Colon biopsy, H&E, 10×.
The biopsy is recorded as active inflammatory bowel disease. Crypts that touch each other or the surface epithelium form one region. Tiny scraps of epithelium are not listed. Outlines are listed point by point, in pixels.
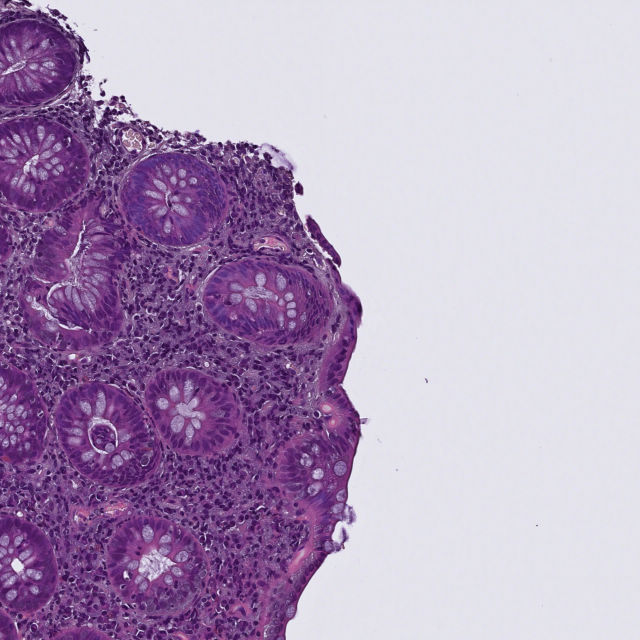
Epithelium:
0,125 0,194 23,209 45,212 78,193 91,169 82,143 44,116
61,30 35,20 0,28 0,107 36,105 57,96 72,81 78,61
211,166 189,154 161,153 129,173 120,194 123,215 103,193 68,204 42,235 18,295 26,328 67,353 110,343 125,320 121,280 131,248 122,219 159,244 197,244 229,207 228,190
310,217 306,220 308,231 329,255 326,261 344,311 339,330 322,362 317,384 320,398 338,412 340,420 334,428 321,428 302,436 279,464 277,480 306,510 311,530 301,559 266,593 261,615 262,639 287,639 287,626 296,614 301,594 328,556 341,548 333,534 347,515 349,479 362,434 358,411 344,381 358,341 363,310 359,299 342,282 340,256
0,359 0,458 15,464 36,461 46,445 45,406 26,376
67,393 54,424 63,449 82,474 113,489 145,482 154,474 159,456 140,409 126,394 101,382
151,382 146,405 160,434 173,449 184,454 210,455 225,448 237,435 240,414 229,390 211,377 191,369 168,369
205,287 203,304 211,320 256,349 311,341 334,315 336,304 316,277 266,259 222,267
0,520 0,600 15,610 30,613 45,604 55,590 56,560 41,531 18,517
55,639 111,639 90,628 73,629 65,632
128,515 108,548 107,566 114,587 124,600 147,615 183,605 198,590 206,571 200,546 187,530 152,515
Epithelium makes up about 50% of the tissue, in 11 regions, 6 cut by the border.